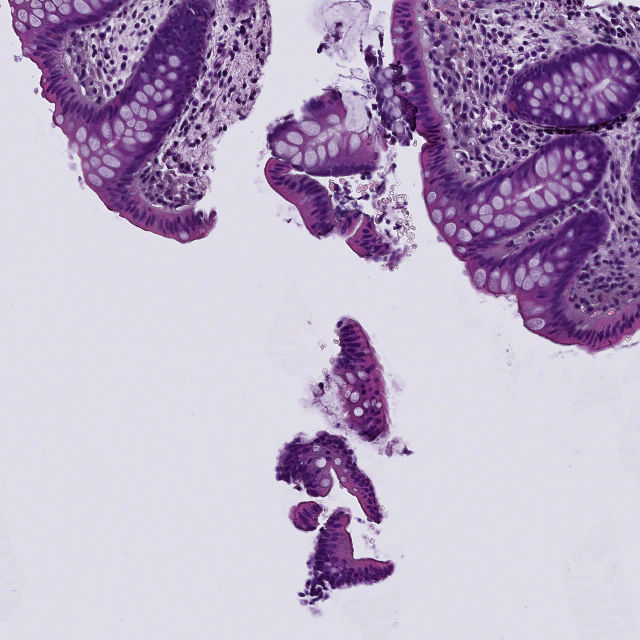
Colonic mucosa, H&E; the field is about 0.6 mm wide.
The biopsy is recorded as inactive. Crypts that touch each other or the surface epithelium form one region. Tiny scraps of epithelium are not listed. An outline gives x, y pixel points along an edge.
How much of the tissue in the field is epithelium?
About 55%.
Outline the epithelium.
7,0 23,53 40,71 42,95 53,105 52,121 76,152 87,185 108,209 144,231 180,243 205,237 217,223 216,211 152,206 142,197 138,178 197,84 215,0 182,0 125,88 106,104 90,100 67,64 68,35 102,21 130,0
330,89 311,100 298,118 269,134 265,176 273,190 298,210 313,235 346,238 361,258 392,267 399,255 373,219 359,211 336,211 316,180 370,174 381,156 372,133 349,127 343,94
394,0 393,59 387,66 375,66 370,74 385,126 408,125 424,140 420,166 428,217 464,264 474,288 514,298 526,328 561,345 595,353 631,338 639,331 639,299 617,302 612,313 586,314 568,301 575,275 608,236 610,225 604,215 581,214 513,253 505,249 504,241 587,198 601,183 608,152 602,140 585,132 605,127 634,108 639,100 637,60 625,50 595,44 523,68 507,92 515,115 530,123 581,133 559,137 516,167 478,181 461,169 452,153 434,99 420,23 422,0
639,145 631,160 629,177 633,201 639,210
344,317 337,324 339,353 333,363 332,384 337,388 347,426 372,443 389,432 387,387 368,335 357,321
285,448 279,461 280,474 288,482 301,484 308,497 291,511 296,529 309,533 317,528 325,509 321,501 335,484 357,500 369,520 381,520 375,488 344,439 322,432 312,439 298,438
337,508 317,537 313,556 315,579 335,589 374,584 391,576 395,568 392,563 355,556 349,530 351,515 345,508